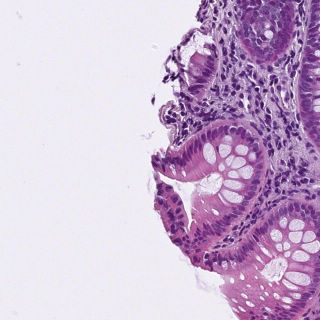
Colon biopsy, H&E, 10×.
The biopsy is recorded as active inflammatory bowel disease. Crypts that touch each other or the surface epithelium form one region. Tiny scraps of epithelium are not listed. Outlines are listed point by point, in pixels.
Epithelium:
155,156 157,175 196,184 188,216 173,187 156,181 154,208 168,236 194,265 224,280 239,319 299,319 319,289 316,206 291,200 237,247 207,253 246,213 261,186 267,160 258,138 242,126 221,123
208,42 201,51 196,49 186,65 186,92 198,99 206,93 218,67 218,49
238,0 241,43 255,61 263,64 275,60 291,43 295,0
311,0 297,97 303,126 319,149 319,0
Epithelium makes up about 55% of the tissue, in 4 regions, 3 cut by the border.